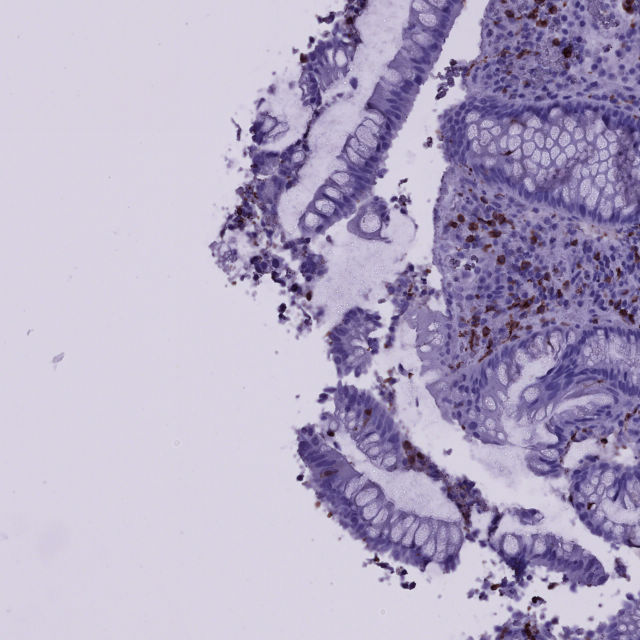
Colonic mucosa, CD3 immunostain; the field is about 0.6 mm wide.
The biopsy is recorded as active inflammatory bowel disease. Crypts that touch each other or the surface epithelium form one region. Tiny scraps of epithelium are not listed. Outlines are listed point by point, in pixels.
Epithelium makes up about 50% of the tissue, in 9 regions, 5 cut by the border.
Epithelium:
(355, 25) (320, 42) (300, 64) (298, 99) (301, 109) (308, 116) (304, 134) (282, 148) (292, 130) (289, 121) (264, 107) (256, 113) (249, 128) (252, 145) (248, 154) (253, 175) (249, 184) (258, 196) (257, 202) (268, 210) (276, 210) (281, 196) (303, 181) (302, 171) (314, 154) (311, 132) (322, 115) (324, 96) (349, 76) (363, 46) (363, 38)
(468, 0) (410, 0) (399, 48) (346, 136) (336, 167) (299, 214) (296, 243) (317, 239) (343, 221) (361, 241) (383, 240) (392, 222) (391, 209) (384, 199) (370, 195)
(440, 117) (443, 157) (484, 186) (606, 231) (639, 224) (639, 116) (587, 100) (472, 93)
(359, 306) (347, 311) (328, 337) (336, 367) (343, 374) (356, 377) (365, 374) (372, 365) (379, 339) (371, 334) (381, 327) (377, 313)
(390, 325) (414, 333) (425, 388) (442, 419) (483, 446) (520, 449) (527, 471) (542, 480) (562, 476) (577, 434) (639, 399) (638, 327) (551, 325) (467, 366) (448, 293) (430, 288) (403, 298)
(337, 386) (326, 400) (331, 407) (297, 436) (297, 454) (318, 499) (369, 551) (411, 568) (435, 566) (443, 573) (454, 572) (467, 543) (465, 526) (459, 520) (400, 506) (378, 481) (357, 468) (343, 452) (342, 440) (349, 440) (374, 469) (405, 475) (410, 462) (404, 435) (393, 414) (372, 393) (352, 384)
(492, 517) (487, 528) (488, 547) (518, 576) (543, 569) (562, 575) (580, 588) (601, 588) (608, 583) (609, 573) (596, 555) (573, 539) (539, 530) (544, 521) (541, 510) (510, 506)
(587, 457) (571, 475) (570, 504) (593, 535) (639, 549) (639, 463) (627, 466)
(639, 595) (626, 601) (618, 613) (610, 619) (606, 630) (606, 639) (639, 639)